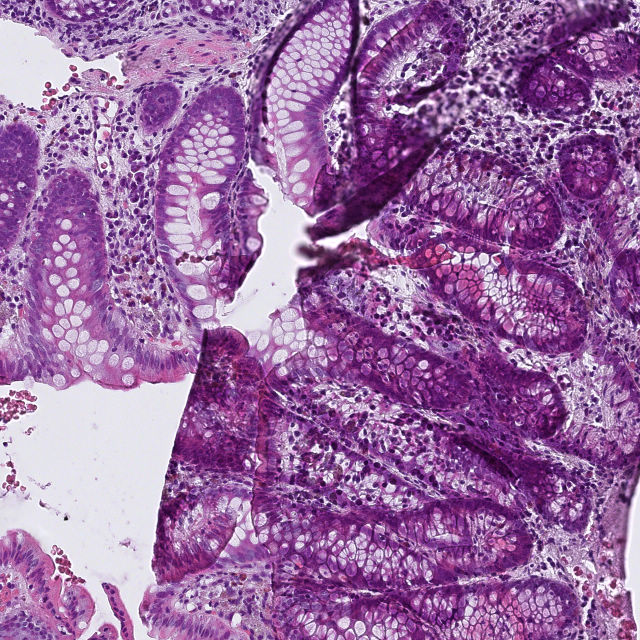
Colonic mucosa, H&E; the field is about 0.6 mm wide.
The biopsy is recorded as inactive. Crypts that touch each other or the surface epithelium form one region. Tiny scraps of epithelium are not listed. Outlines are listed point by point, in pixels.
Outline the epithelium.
(24, 123) (0, 132) (0, 254) (16, 243) (38, 183) (40, 143)
(51, 183) (29, 250) (24, 323) (0, 347) (0, 386) (93, 381) (127, 391) (193, 374) (173, 452) (257, 485) (201, 490) (159, 510) (156, 584) (139, 606) (151, 637) (241, 639) (179, 606) (177, 593) (199, 572) (275, 567) (272, 617) (284, 639) (564, 639) (578, 624) (574, 591) (553, 579) (463, 583) (528, 561) (532, 508) (571, 534) (589, 523) (589, 489) (524, 439) (615, 471) (639, 461) (638, 386) (591, 329) (580, 289) (501, 249) (533, 252) (559, 238) (564, 215) (550, 186) (496, 155) (425, 143) (384, 92) (421, 45) (453, 74) (467, 47) (458, 18) (466, 0) (406, 7) (361, 44) (358, 0) (304, 11) (255, 88) (252, 156) (307, 215) (326, 206) (335, 179) (323, 115) (351, 78) (357, 170) (396, 197) (371, 219) (371, 237) (498, 337) (545, 355) (589, 354) (609, 427) (571, 420) (543, 372) (512, 367) (497, 350) (436, 354) (319, 286) (297, 293) (264, 332) (222, 325) (217, 302) (234, 300) (260, 256) (269, 205) (248, 170) (232, 223) (247, 125) (230, 87) (203, 92) (159, 156) (156, 236) (187, 326) (170, 347) (147, 342) (113, 298) (90, 178) (69, 169)
(44, 1) (49, 11) (60, 19) (72, 23) (84, 23) (96, 21) (112, 13) (127, 0)
(171, 83) (161, 83) (151, 88) (143, 98) (140, 120) (144, 130) (149, 133) (163, 128) (178, 111) (182, 96)
(189, 3) (202, 17) (218, 21) (232, 16) (244, 0) (189, 0)
(627, 8) (595, 7) (556, 26) (547, 51) (529, 58) (518, 76) (522, 100) (558, 119) (575, 117) (590, 107) (596, 81) (618, 80) (638, 69) (639, 33) (622, 28) (630, 17)
(582, 135) (561, 148) (557, 156) (560, 177) (570, 193) (587, 204) (592, 223) (612, 257) (608, 290) (613, 307) (624, 318) (639, 324) (639, 249) (631, 248) (633, 233) (628, 219) (620, 213) (627, 203) (617, 152) (606, 135)
(0, 539) (0, 573) (18, 574) (27, 583) (31, 599) (26, 607) (0, 618) (0, 639) (79, 639) (96, 611) (91, 595) (64, 581) (52, 559) (28, 533) (12, 531)
(105, 583) (103, 588) (110, 606) (119, 620) (119, 626) (116, 627) (106, 622) (87, 639) (135, 639) (134, 626) (120, 597) (119, 590) (114, 585)
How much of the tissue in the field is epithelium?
About 65%.